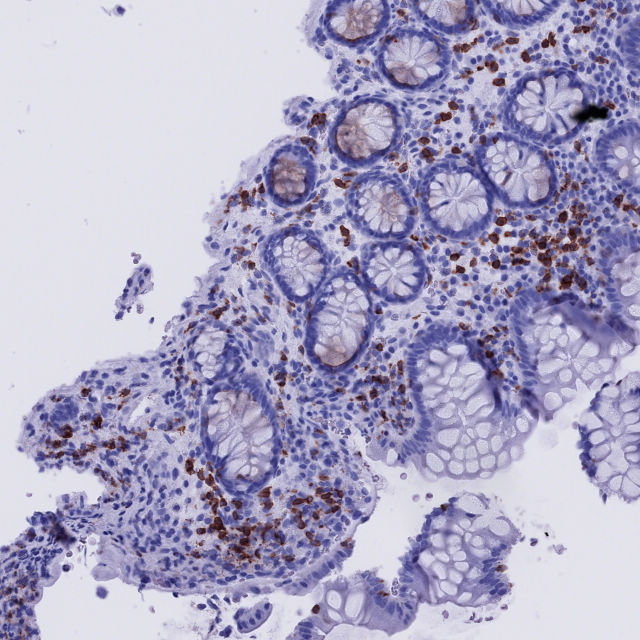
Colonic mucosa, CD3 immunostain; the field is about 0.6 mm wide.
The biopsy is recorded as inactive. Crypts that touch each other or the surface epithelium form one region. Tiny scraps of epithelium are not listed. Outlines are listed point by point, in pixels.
Epithelium:
325,9 325,31 332,40 347,48 374,42 390,19 388,0 334,0
377,96 350,101 332,125 331,151 351,167 367,167 393,154 401,139 402,124 398,108
398,29 385,38 376,53 380,72 395,88 405,92 421,92 440,83 451,64 448,48 432,33 416,28
413,12 428,25 443,33 460,36 475,26 478,1 497,23 509,28 530,28 548,19 564,0 526,0 527,8 520,4 514,8 512,0 410,0
524,76 502,105 504,122 534,141 560,146 570,143 594,112 587,86 563,67
629,121 603,132 593,152 603,172 639,197 639,122
638,17 635,21 630,24 626,31 623,33 620,47 629,67 639,73 639,17
389,174 362,175 347,192 348,219 373,240 353,269 335,268 317,234 297,225 275,231 260,248 280,290 307,306 306,352 326,374 346,371 366,350 377,324 376,297 407,304 426,285 424,254 409,241 415,207 406,187
300,145 281,146 270,158 265,171 270,198 284,208 303,203 314,189 317,178 313,157
639,231 617,228 600,241 609,305 603,317 569,291 531,288 512,303 521,373 514,402 502,395 493,359 461,326 439,322 420,332 404,361 416,429 407,438 377,435 369,457 455,481 487,480 519,460 538,423 568,401 563,388 614,374 639,346 639,298 621,292 639,277
554,163 539,147 510,134 484,136 468,165 442,161 420,180 424,219 440,235 473,239 499,218 497,202 532,209 553,201 558,194; excluding 478,181 478,185 475,188 471,190 468,190 464,196 462,197 446,214 444,215 438,215 437,214 437,211 440,207 447,206 452,201 452,199 457,195 458,193 458,188 461,182 461,177 463,174 467,173 471,176 472,179
205,319 193,328 187,344 189,362 212,386 201,408 200,437 225,490 247,496 263,488 279,470 281,423 259,376 245,365 232,331 218,319
637,373 604,383 588,409 603,425 579,427 581,462 590,479 604,494 630,503 639,499; excluding 619,441 621,443 621,448 624,452 624,457 629,464 629,467 623,473 615,471 604,482 602,482 598,475 600,463 611,454 612,450 610,444 612,442
520,533 511,522 505,534 489,525 477,527 480,515 461,508 462,496 456,494 426,517 403,561 395,595 374,571 358,572 352,581 328,581 312,615 286,639 325,639 340,625 390,636 407,629 423,604 498,605 511,592 506,560
268,599 265,598 240,615 235,624 239,633 251,633 259,629 270,618 273,612 273,605
354,543 350,540 343,542 319,564 305,571 298,578 280,584 280,588 290,595 304,595 311,592 333,569 342,568 342,563 353,552
Epithelium makes up about 40% of the tissue, in 16 regions, 7 cut by the border.